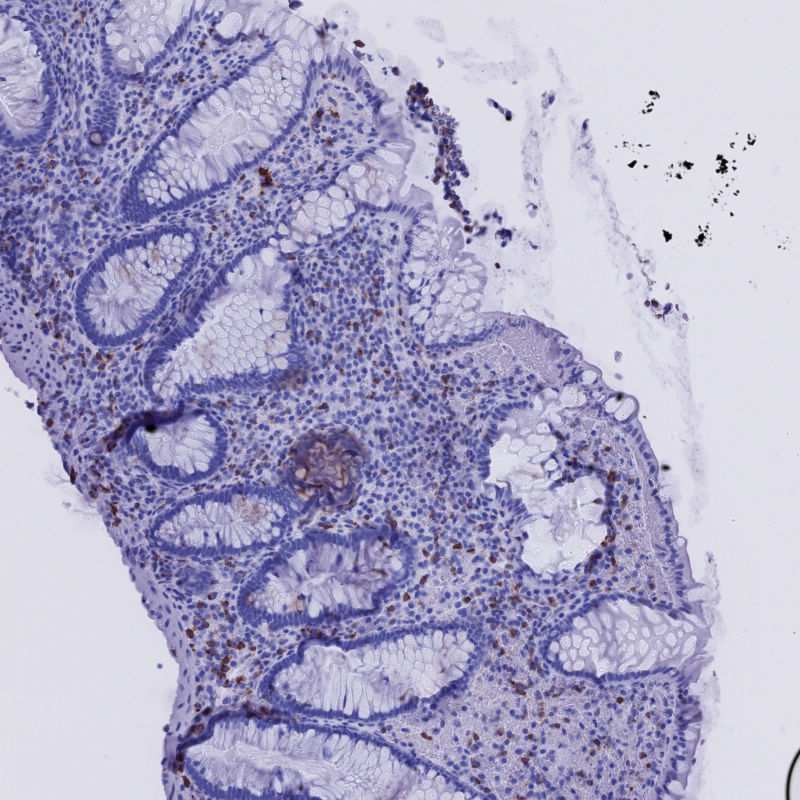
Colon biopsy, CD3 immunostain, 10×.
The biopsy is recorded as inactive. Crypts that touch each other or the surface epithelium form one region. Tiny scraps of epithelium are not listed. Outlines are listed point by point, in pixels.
Epithelium makes up about 50% of the tissue, in 7 regions, 3 cut by the border.
Epithelium:
0,0 0,143 23,152 43,146 56,124 55,62 37,24
112,0 98,30 101,83 78,149 89,159 104,154 116,137 126,90 143,85 194,26 204,25 223,48 261,44 194,97 144,154 119,196 127,224 147,224 232,188 297,131 322,81 350,88 369,108 372,144 327,179 290,196 274,228 228,261 156,342 142,371 152,409 124,429 127,450 170,483 213,477 228,458 229,433 211,411 194,406 194,398 275,391 301,377 310,350 298,333 292,300 296,257 333,241 361,215 398,221 403,249 396,288 401,314 421,348 446,356 492,347 514,354 539,377 526,397 490,412 475,450 482,491 509,526 516,562 543,586 567,581 618,535 616,487 604,468 572,454 562,413 606,423 634,453 650,542 671,597 599,595 559,622 539,654 561,676 595,685 667,680 675,693 672,745 649,799 689,799 708,723 704,695 712,684 705,674 715,661 709,646 719,598 694,576 689,540 675,513 677,485 651,444 639,399 609,384 556,328 486,306 490,274 469,249 462,222 442,216 433,193 409,174 418,144 404,106 328,25 261,0; excluding 522,559 527,553 531,530 539,522 543,521 548,525 548,532 557,545 563,545 576,534 586,539 591,527 604,531 603,539 597,541 581,560 574,563 560,559 549,567 537,569; excluding 517,456 517,463 511,466 508,473 499,472 495,475 493,480 490,479 492,462 490,453 493,449 495,449 498,452 501,452 502,449 505,448 507,454
199,231 167,225 108,246 75,290 75,315 88,339 119,347 141,337 201,258
371,456 347,431 311,431 274,484 240,483 176,503 150,527 151,546 176,557 214,559 273,549 304,516 350,500
417,551 390,523 346,534 314,528 260,567 237,607 250,625 271,632 370,615 413,575
489,634 474,618 453,618 350,641 317,635 270,670 259,695 308,717 364,723 406,718 468,688 490,645
173,758 216,799 492,799 381,737 246,708 192,728